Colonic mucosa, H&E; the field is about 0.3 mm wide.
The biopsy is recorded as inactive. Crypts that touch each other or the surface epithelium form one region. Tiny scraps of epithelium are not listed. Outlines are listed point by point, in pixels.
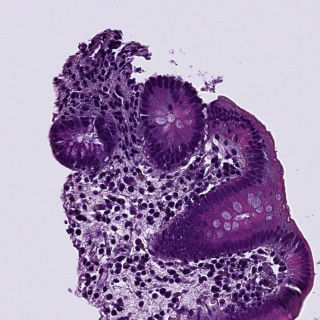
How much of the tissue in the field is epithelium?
About 40%.
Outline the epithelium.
(57, 121) (49, 134) (56, 159) (75, 171) (94, 173) (102, 169) (118, 143) (113, 125) (102, 117) (73, 116)
(151, 78) (139, 105) (139, 134) (148, 163) (173, 171) (207, 138) (229, 141) (243, 158) (239, 177) (196, 201) (154, 235) (154, 254) (168, 261) (199, 261) (270, 248) (286, 271) (280, 290) (251, 307) (199, 310) (189, 318) (296, 319) (313, 286) (314, 260) (291, 218) (284, 170) (270, 133) (224, 96) (206, 105) (186, 81) (167, 75)